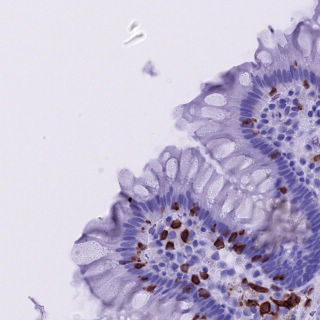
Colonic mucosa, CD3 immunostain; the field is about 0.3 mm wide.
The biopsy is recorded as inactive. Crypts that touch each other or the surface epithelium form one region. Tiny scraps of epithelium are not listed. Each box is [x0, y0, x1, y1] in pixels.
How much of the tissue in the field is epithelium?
About 70%.
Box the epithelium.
[73, 0, 319, 319]